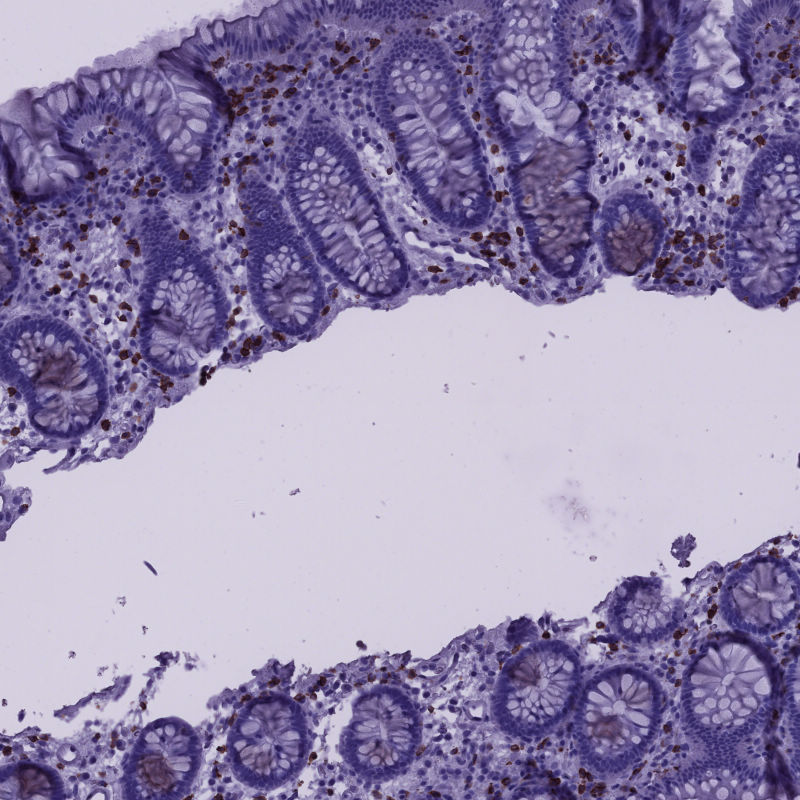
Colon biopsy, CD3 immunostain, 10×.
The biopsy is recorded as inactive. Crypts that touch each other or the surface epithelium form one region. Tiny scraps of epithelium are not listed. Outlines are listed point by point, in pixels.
Epithelium:
0,176 25,205 67,207 96,177 82,139 105,126 139,136 174,195 198,196 214,177 228,102 215,70 284,56 311,31 336,26 382,43 372,103 420,204 455,233 480,230 493,210 488,161 460,72 433,30 468,12 480,19 482,110 507,160 531,254 552,278 569,281 597,246 610,275 632,278 658,261 667,226 643,192 621,188 602,207 593,192 598,146 573,80 580,18 603,14 640,66 670,55 677,109 698,128 689,173 706,186 717,132 740,115 754,87 759,32 780,21 799,40 799,0 260,0 238,16 200,20 137,62 98,65 20,92 0,115
303,123 284,164 291,209 342,285 369,298 399,293 409,263 356,153 330,123 318,118
0,217 0,306 2,306 18,289 22,280 22,267 17,243
159,209 133,224 143,267 137,342 151,369 189,379 229,340 232,303 204,251
251,172 236,187 250,299 268,327 286,337 301,338 322,320 326,285 277,192 264,177
777,136 754,159 733,209 727,276 734,295 755,309 782,301 799,273 799,138
17,318 0,333 0,380 22,395 38,433 57,440 85,437 109,404 101,363 65,323 48,316
685,597 670,598 666,595 664,581 658,575 632,578 615,590 608,619 624,641 641,646 659,646 679,629 685,612
787,559 759,554 726,579 718,611 729,629 709,634 682,675 690,755 615,799 799,799 799,644 782,671 756,639 799,617 799,573; excluding 785,715 786,752 775,761 764,760 752,751 752,742 763,730 776,724 781,715
0,768 0,799 66,799 62,778 41,760 25,758
197,731 178,717 147,723 123,766 121,799 183,799 201,767 203,744
278,692 250,701 234,720 228,736 228,758 235,775 257,790 271,791 293,782 307,766 311,750 309,724 302,706
377,686 355,700 340,746 347,763 362,778 387,782 406,773 419,756 423,723 411,698 398,688
506,664 491,698 491,719 505,734 542,737 571,720 578,759 604,780 647,755 665,714 665,694 648,673 621,664 585,680 578,655 560,640 536,640
578,797 563,785 544,783 521,785 507,799 578,799
Epithelium makes up about 55% of the tissue, in 15 regions, 8 cut by the border.